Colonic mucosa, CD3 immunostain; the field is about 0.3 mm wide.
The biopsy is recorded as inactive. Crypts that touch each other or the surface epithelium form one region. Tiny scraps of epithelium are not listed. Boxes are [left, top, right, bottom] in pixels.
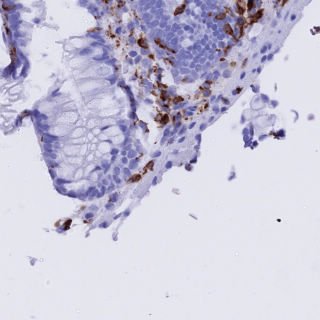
Epithelium makes up about 50% of the tissue, in 3 regions, 3 cut by the border.
Epithelium:
[0, 0, 147, 202]
[0, 0, 50, 88]
[127, 0, 231, 86]